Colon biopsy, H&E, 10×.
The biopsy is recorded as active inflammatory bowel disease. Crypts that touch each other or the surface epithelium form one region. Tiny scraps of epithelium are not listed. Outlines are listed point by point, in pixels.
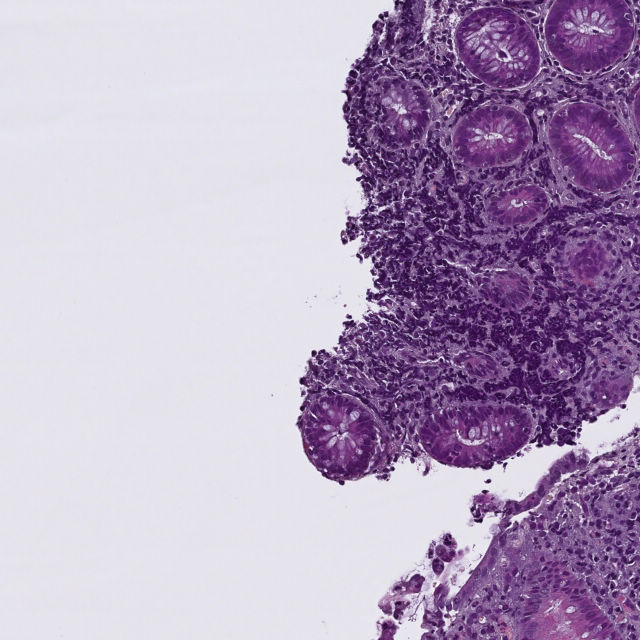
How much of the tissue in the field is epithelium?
About 30%.
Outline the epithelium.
397,77 382,87 375,109 376,122 383,135 402,146 423,137 431,118 431,105 420,86
519,112 501,105 489,105 471,114 455,133 458,156 476,167 516,159 530,139 528,125
458,25 455,44 460,58 488,84 511,89 537,74 541,60 537,42 511,11 486,7 473,11
549,14 547,46 564,66 578,73 616,62 634,37 623,0 558,0
562,108 550,123 549,140 565,172 580,185 599,192 622,186 632,175 636,157 619,122 594,106
546,194 531,184 500,185 488,197 489,215 495,223 506,227 527,224 547,206
595,241 587,243 571,259 571,266 575,272 587,279 597,276 607,262 607,255 604,249
451,360 454,367 481,378 494,377 500,372 491,356 476,351 457,352
478,277 476,287 479,292 498,305 518,307 524,304 528,297 529,286 519,275 511,271 494,271
605,370 594,380 591,396 597,404 604,408 614,407 626,399 632,387 632,380 629,376 620,374 615,370
326,396 316,401 302,420 306,453 319,470 332,478 359,477 367,469 376,446 375,422 368,410 352,398
533,424 513,406 462,407 426,418 419,437 429,455 445,465 489,468 521,449
587,461 573,454 563,457 551,467 535,490 523,501 513,499 500,500 487,490 483,490 480,494 474,496 473,505 470,508 474,521 481,522 487,512 493,512 495,515 500,513 499,532 481,564 455,596 449,597 448,589 443,585 435,590 431,605 423,615 422,626 426,632 421,639 436,639 453,609 461,609 475,597 496,567 507,541 520,528 520,524 517,522 512,523 511,519 539,504 564,475 575,469 585,468
424,578 418,574 413,575 409,580 401,577 400,580 397,581 391,588 393,594 387,594 383,597 378,604 379,607 385,614 392,615 394,618 399,619 404,614 404,610 411,606 411,602 406,600 404,596 406,594 418,593
449,533 444,534 437,541 432,540 425,555 430,560 428,565 431,568 432,572 439,574 444,569 445,562 450,564 463,554 462,550 455,550 457,544
530,556 521,576 522,603 513,616 518,639 624,639 565,561 544,550